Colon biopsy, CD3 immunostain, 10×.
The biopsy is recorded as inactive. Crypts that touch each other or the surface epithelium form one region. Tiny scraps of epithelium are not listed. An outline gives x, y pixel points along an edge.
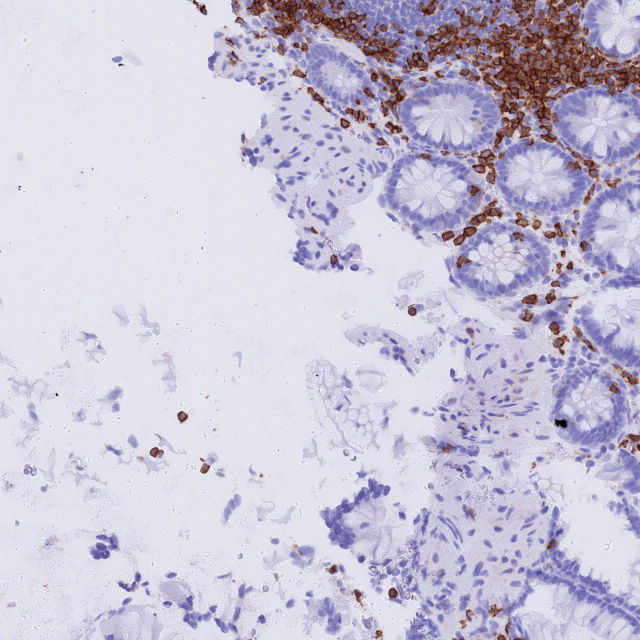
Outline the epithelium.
(314, 45) (306, 54) (311, 83) (340, 108) (367, 108) (374, 99) (374, 89) (364, 68) (334, 46)
(400, 105) (400, 123) (413, 142) (446, 152) (473, 153) (489, 145) (501, 121) (497, 98) (470, 83) (437, 82)
(560, 98) (552, 115) (553, 123) (561, 137) (582, 156) (612, 165) (639, 151) (637, 96) (608, 86) (592, 86)
(592, 2) (585, 21) (589, 45) (608, 58) (633, 60) (639, 53) (639, 12) (625, 16) (629, 3) (634, 0) (639, 3) (639, 0)
(402, 155) (385, 182) (384, 198) (406, 221) (431, 232) (463, 225) (479, 208) (486, 193) (468, 166) (431, 151)
(536, 234) (504, 222) (491, 223) (464, 244) (449, 265) (457, 280) (480, 299) (512, 297) (549, 272) (550, 249)
(497, 153) (495, 184) (516, 209) (538, 216) (564, 214) (588, 195) (589, 179) (580, 164) (552, 143) (523, 138)
(639, 181) (605, 190) (584, 213) (578, 249) (585, 263) (606, 276) (595, 291) (598, 295) (609, 289) (639, 288) (639, 224) (634, 237) (625, 236) (632, 219) (639, 220)
(584, 367) (560, 382) (553, 393) (550, 418) (564, 440) (596, 447) (613, 440) (624, 428) (628, 402) (612, 375)
(583, 304) (576, 312) (592, 341) (614, 360) (628, 367) (639, 368) (639, 344) (633, 337) (624, 334) (625, 331) (639, 330) (639, 317) (613, 304) (609, 307) (613, 319) (599, 320) (593, 315) (596, 304) (591, 300)
(369, 480) (351, 500) (345, 499) (335, 508) (326, 510) (323, 520) (335, 546) (352, 551) (360, 544) (370, 547) (367, 555) (374, 560) (383, 540) (379, 522) (386, 514) (384, 500) (391, 488) (386, 483)
(621, 452) (602, 466) (598, 476) (607, 483) (616, 483) (612, 486) (617, 499) (609, 500) (606, 507) (615, 516) (627, 522) (624, 524) (626, 530) (639, 540) (639, 511) (630, 500) (639, 494) (639, 461)
(113, 534) (99, 534) (97, 536) (99, 541) (90, 550) (92, 556) (95, 559) (106, 559) (109, 557) (111, 551) (116, 550) (119, 547) (117, 538)
(103, 614) (100, 623) (103, 639) (158, 639) (163, 628) (139, 604) (124, 604)
(158, 584) (158, 596) (161, 598) (162, 607) (164, 609) (175, 607) (180, 610) (181, 621) (191, 629) (196, 629) (201, 622) (212, 620) (223, 634) (231, 633) (233, 635) (232, 639) (258, 639) (260, 637) (257, 633) (257, 627) (262, 627) (265, 624) (260, 624) (256, 621) (255, 626) (252, 627) (246, 635) (243, 634) (242, 616) (247, 612) (256, 611) (246, 604) (250, 593) (248, 588) (239, 588) (234, 604) (228, 606) (218, 614) (218, 606) (215, 603) (210, 604) (204, 612) (196, 610) (194, 607) (194, 593) (186, 582) (177, 579) (177, 573) (175, 571) (168, 571) (164, 575) (165, 580)
(310, 544) (299, 545) (296, 550) (291, 547) (287, 551) (288, 557) (295, 566) (304, 569) (310, 567) (313, 564) (316, 549)
(311, 605) (309, 618) (312, 623) (322, 625) (324, 631) (329, 635) (335, 636) (336, 639) (355, 639) (350, 631) (342, 636) (339, 635) (342, 627) (347, 625) (349, 616) (345, 607) (338, 601) (325, 597)
(406, 632) (406, 639) (446, 639) (442, 636) (437, 625) (428, 618) (414, 620)
(496, 603) (510, 639) (570, 639) (572, 624) (600, 638) (589, 639) (639, 639) (639, 588) (631, 581) (639, 582) (639, 558) (630, 565) (627, 589) (612, 592) (610, 580) (594, 577) (592, 569) (583, 574) (581, 560) (560, 548) (568, 527) (556, 523) (546, 547) (552, 568) (528, 569); excluding (518, 610) (526, 605) (526, 600) (535, 592) (537, 585) (552, 588) (552, 607) (555, 614) (563, 620) (559, 623) (553, 623) (550, 619) (541, 615) (534, 616) (529, 612) (521, 613)
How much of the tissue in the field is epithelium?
About 35%.